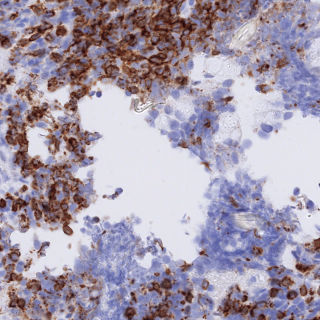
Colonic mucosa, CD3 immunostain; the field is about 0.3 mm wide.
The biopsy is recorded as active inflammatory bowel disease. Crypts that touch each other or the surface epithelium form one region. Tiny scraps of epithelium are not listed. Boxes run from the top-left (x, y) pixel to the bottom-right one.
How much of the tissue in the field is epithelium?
About 20%.
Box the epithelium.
(147, 78) to (298, 277)
(252, 94) to (297, 140)
(295, 19) to (319, 88)